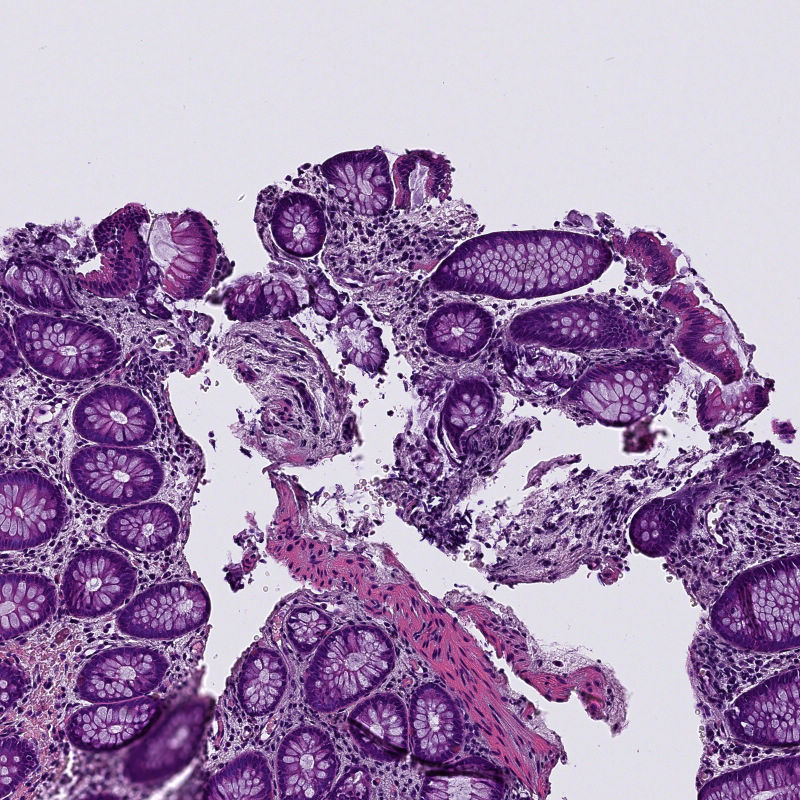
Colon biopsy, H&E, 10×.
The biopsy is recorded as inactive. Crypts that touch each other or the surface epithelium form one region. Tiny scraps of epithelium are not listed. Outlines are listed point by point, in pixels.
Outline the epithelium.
(131, 204) (94, 229) (100, 265) (74, 278) (82, 289) (105, 299) (133, 294) (145, 316) (165, 321) (179, 312) (179, 303) (197, 300) (208, 289) (217, 240) (202, 214) (189, 209) (168, 214) (175, 254) (163, 265) (146, 240) (148, 214)
(290, 193) (272, 213) (273, 236) (288, 257) (309, 258) (322, 248) (327, 232) (325, 214) (315, 198) (305, 193)
(455, 168) (443, 153) (430, 149) (408, 151) (392, 166) (381, 151) (362, 149) (329, 159) (322, 173) (329, 196) (356, 213) (363, 222) (382, 218) (392, 208) (408, 210) (412, 195) (410, 176) (416, 169) (428, 171) (426, 198) (443, 202) (449, 198)
(431, 277) (434, 288) (441, 292) (528, 301) (590, 284) (608, 269) (613, 253) (619, 252) (644, 267) (655, 298) (678, 318) (677, 346) (687, 359) (717, 376) (723, 385) (738, 381) (744, 371) (739, 355) (724, 340) (727, 328) (723, 318) (682, 281) (669, 248) (643, 231) (626, 238) (615, 235) (611, 245) (593, 236) (551, 229) (493, 232) (462, 244)
(0, 323) (0, 381) (19, 368) (22, 355) (42, 374) (64, 382) (99, 375) (119, 355) (109, 332) (81, 320) (24, 315) (14, 324) (15, 340)
(0, 272) (2, 289) (16, 303) (46, 311) (74, 310) (77, 307) (67, 293) (60, 272) (43, 259) (15, 257)
(224, 294) (228, 317) (244, 323) (266, 319) (281, 321) (305, 310) (328, 321) (335, 320) (336, 334) (343, 338) (344, 364) (356, 367) (365, 375) (378, 374) (386, 366) (390, 353) (383, 342) (382, 330) (319, 270) (305, 274) (301, 281) (246, 278)
(449, 303) (429, 319) (425, 339) (436, 353) (464, 361) (485, 346) (492, 334) (494, 319) (477, 304)
(474, 377) (466, 378) (455, 385) (449, 392) (441, 412) (450, 442) (460, 454) (465, 453) (467, 439) (491, 417) (496, 405) (487, 384)
(509, 329) (515, 341) (553, 350) (628, 349) (649, 340) (612, 306) (583, 300) (524, 312)
(680, 365) (676, 360) (659, 358) (598, 365) (575, 384) (565, 401) (581, 416) (601, 425) (630, 428) (658, 412)
(774, 381) (765, 378) (763, 386) (750, 384) (748, 389) (723, 398) (720, 388) (711, 380) (698, 395) (696, 418) (701, 427) (713, 436) (727, 436) (759, 415) (768, 405) (768, 391) (774, 389)
(38, 472) (25, 469) (0, 475) (0, 552) (40, 546) (57, 536) (67, 520) (61, 490)
(104, 385) (75, 408) (76, 430) (92, 444) (73, 457) (70, 475) (90, 500) (120, 508) (106, 524) (113, 541) (135, 553) (156, 553) (177, 540) (181, 525) (169, 505) (152, 500) (165, 479) (153, 454) (144, 449) (157, 421) (135, 392)
(713, 486) (690, 485) (669, 497) (659, 497) (645, 504) (629, 525) (629, 535) (636, 549) (652, 558) (667, 554) (682, 535) (692, 530) (698, 511) (711, 495)
(778, 448) (769, 441) (744, 444) (722, 458) (721, 472) (732, 477) (742, 470) (763, 466) (778, 454)
(46, 577) (25, 572) (0, 573) (0, 644) (29, 633) (54, 614) (57, 594)
(111, 550) (93, 548) (79, 552) (68, 564) (62, 581) (62, 600) (69, 613) (86, 620) (101, 617) (131, 595) (137, 583) (136, 572) (125, 558)
(212, 603) (198, 583) (172, 581) (154, 585) (120, 613) (117, 625) (137, 639) (176, 639) (201, 628) (208, 621)
(305, 605) (291, 612) (286, 632) (296, 649) (317, 650) (306, 670) (304, 688) (310, 706) (327, 714) (348, 707) (384, 682) (395, 667) (396, 652) (379, 626) (362, 623) (334, 630) (328, 614)
(799, 554) (777, 558) (739, 575) (710, 613) (715, 632) (750, 652) (772, 654) (799, 648)
(24, 739) (0, 738) (0, 799) (16, 791) (36, 768) (37, 751)
(8, 663) (0, 663) (0, 716) (13, 707) (24, 694) (27, 683) (25, 676)
(107, 649) (80, 672) (77, 690) (87, 705) (68, 720) (66, 734) (76, 748) (95, 756) (127, 749) (123, 773) (133, 783) (166, 781) (201, 752) (211, 709) (194, 695) (175, 704) (154, 695) (168, 667) (160, 651) (148, 646)
(266, 759) (254, 752) (236, 757) (204, 784) (200, 799) (274, 799)
(270, 646) (256, 647) (244, 659) (237, 678) (239, 704) (253, 718) (270, 715) (279, 707) (290, 678) (284, 659)
(282, 741) (275, 763) (280, 799) (372, 799) (372, 780) (362, 766) (335, 781) (341, 762) (326, 732) (302, 725)
(350, 714) (350, 733) (368, 756) (389, 763) (412, 750) (429, 769) (419, 799) (504, 798) (506, 779) (491, 760) (472, 755) (449, 763) (461, 750) (465, 726) (457, 701) (439, 684) (421, 685) (408, 707) (392, 693) (379, 693)
(799, 756) (769, 758) (710, 780) (697, 799) (799, 799)
(799, 666) (765, 680) (735, 702) (726, 714) (734, 737) (778, 750) (799, 746)
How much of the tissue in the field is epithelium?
About 40%.